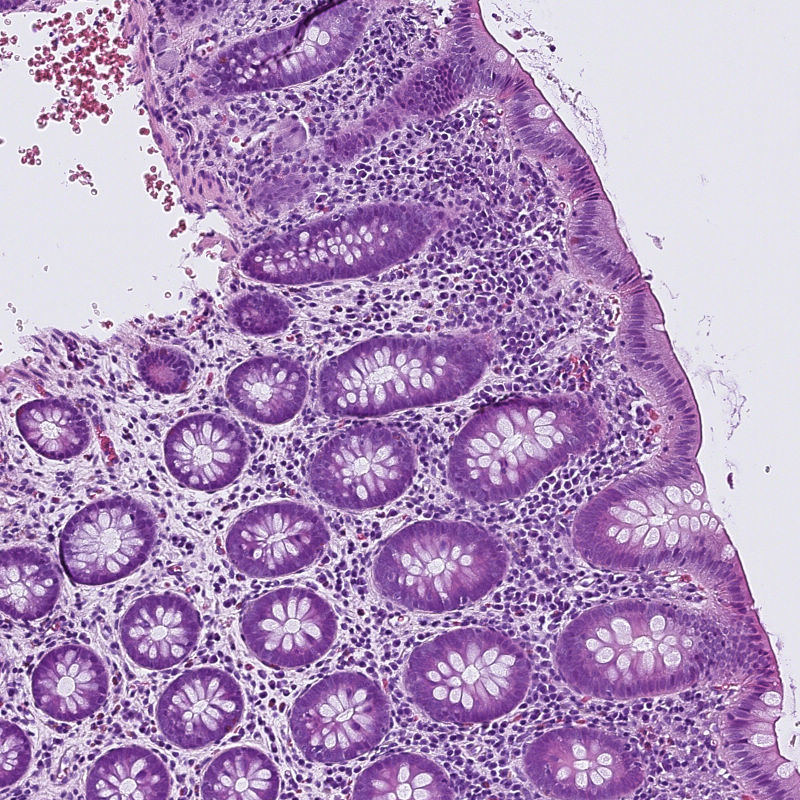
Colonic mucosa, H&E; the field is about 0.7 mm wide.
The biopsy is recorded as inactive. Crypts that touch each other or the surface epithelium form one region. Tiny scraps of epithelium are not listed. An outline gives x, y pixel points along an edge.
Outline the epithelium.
168,16 176,26 184,28 218,15 240,0 170,0
402,0 332,1 318,6 293,25 221,51 200,73 199,90 216,101 318,78 343,65 360,43 366,24 398,8
453,0 442,55 418,66 361,121 326,139 323,153 331,163 346,164 409,119 431,119 466,101 492,98 511,135 554,174 571,206 572,265 619,298 619,352 666,423 660,450 581,509 573,544 596,566 680,572 711,594 701,609 620,600 588,610 561,636 557,664 572,688 609,700 662,696 695,683 739,684 724,715 725,759 748,799 799,799 799,771 780,773 788,761 776,731 784,699 778,661 737,549 708,499 697,459 700,410 659,302 586,150 488,31 480,0
445,217 419,204 365,205 269,237 244,256 242,267 254,280 281,286 368,277 421,250
308,186 296,176 273,178 254,189 254,201 265,213 275,216 298,203
136,361 140,378 156,392 167,396 177,395 190,383 193,366 189,357 173,347 155,347
266,355 236,368 226,381 226,394 239,413 258,423 274,426 292,419 299,412 309,380 303,367 281,355
228,309 231,320 236,327 245,334 257,337 271,336 281,332 295,320 295,316 286,302 269,293 242,295 235,299
490,344 469,334 376,336 324,366 320,403 330,415 363,419 453,401 480,381 492,356
18,410 16,423 21,435 36,453 61,462 75,458 91,441 84,414 66,400 37,399
146,504 133,497 105,498 89,504 67,522 59,537 58,554 71,582 87,587 112,583 129,576 147,560 157,524
187,417 167,434 165,463 189,489 205,493 221,490 242,472 249,456 246,437 239,426 222,416
311,507 280,501 248,511 227,535 229,559 239,570 259,579 282,577 312,563 329,533
404,436 372,425 347,428 311,463 312,490 329,505 350,511 394,501 409,487 417,470 413,449
602,416 579,395 517,396 493,403 454,439 449,481 457,493 479,503 521,497 594,445 605,425
17,546 0,553 0,610 16,620 31,622 54,608 62,584 46,555 31,546
178,595 141,598 124,615 120,638 138,665 150,670 169,668 194,649 200,619 190,603
301,587 285,587 265,595 242,623 250,651 272,666 306,666 321,658 335,640 338,621 330,604
467,522 420,521 391,536 373,569 380,593 409,610 435,614 484,597 501,582 509,557 498,539
418,647 404,684 435,720 487,723 512,711 528,689 532,667 523,651 501,633 463,628
0,720 0,789 18,782 27,773 32,758 32,743 25,732
65,644 50,651 34,670 32,695 47,715 63,722 77,722 92,716 105,703 110,680 94,651
171,778 164,764 145,748 116,748 90,771 86,799 167,799
215,667 186,672 159,698 158,724 183,749 195,750 219,741 243,716 245,702 239,685
203,778 203,799 275,799 281,777 263,752 235,747 217,757
362,674 335,673 296,701 289,725 307,758 340,764 370,751 387,732 389,701
445,772 436,763 405,752 369,766 355,784 353,799 454,799
523,758 525,772 536,787 559,799 618,799 635,790 644,777 638,752 617,737 588,727 547,732
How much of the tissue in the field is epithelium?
About 45%.